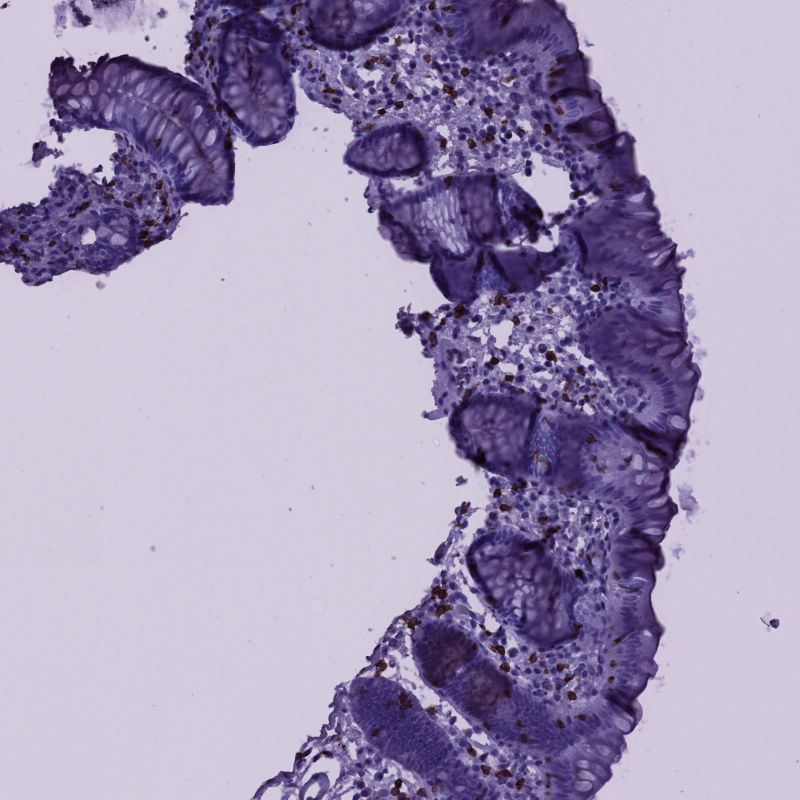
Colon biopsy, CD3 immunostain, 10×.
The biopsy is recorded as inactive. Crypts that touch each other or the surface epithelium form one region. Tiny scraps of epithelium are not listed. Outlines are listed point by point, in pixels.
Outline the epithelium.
54,69 49,92 61,121 50,124 58,134 89,126 126,132 170,170 182,197 231,202 233,141 198,86 127,55 99,62 89,74 69,58
245,12 222,28 216,84 244,139 269,145 283,139 295,120 292,76 281,50 283,31 269,19
307,38 340,52 367,48 397,25 397,14 407,0 312,0
432,145 417,126 396,122 357,140 348,149 347,162 368,176 408,175 425,166
451,0 449,29 475,54 523,49 541,65 552,117 578,143 600,198 566,232 569,248 582,267 641,284 633,305 590,325 589,357 606,372 638,381 651,409 626,420 583,409 556,415 521,399 476,396 461,404 450,426 484,470 531,476 617,510 605,601 507,527 484,531 465,556 487,604 522,640 550,648 579,636 607,652 609,672 597,698 577,711 536,701 512,687 471,636 447,620 411,631 412,659 424,684 496,740 543,762 543,799 595,799 641,719 639,698 657,671 662,631 652,594 675,515 670,471 687,441 699,382 686,344 686,270 661,228 655,194 635,168 634,138 617,129 590,83 565,9 556,0
133,214 113,208 80,222 70,231 66,250 79,267 91,273 104,273 121,265 135,253 139,242 138,220
378,208 379,224 399,255 429,263 449,300 478,298 483,290 535,278 544,268 536,252 492,245 531,232 553,235 543,227 535,200 493,174 442,177 402,198 386,199
355,678 347,696 353,715 385,757 438,789 446,799 493,799 490,790 477,774 470,773 445,731 414,694 382,676
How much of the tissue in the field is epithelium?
About 50%.